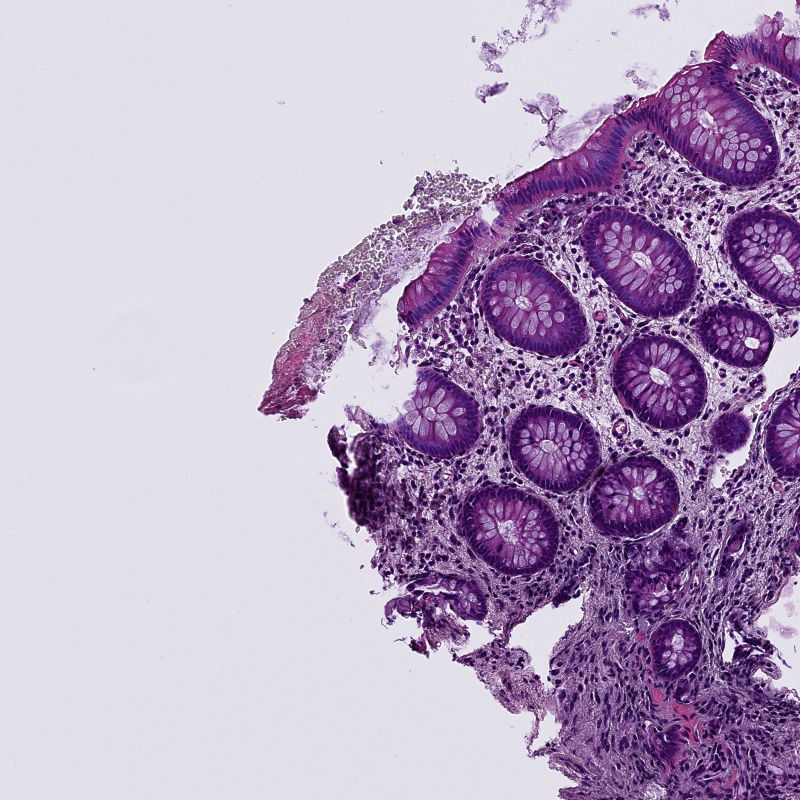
Colonic mucosa, H&E; the field is about 0.7 mm wide.
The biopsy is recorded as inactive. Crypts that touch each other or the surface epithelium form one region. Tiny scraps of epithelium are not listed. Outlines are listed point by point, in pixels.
Epithelium:
(799, 32) (785, 34) (776, 20) (743, 35) (717, 35) (702, 63) (609, 118) (579, 149) (509, 183) (493, 200) (491, 222) (470, 216) (434, 249) (399, 299) (398, 319) (412, 332) (438, 314) (474, 258) (524, 212) (556, 197) (610, 190) (639, 135) (659, 136) (702, 174) (745, 189) (769, 180) (781, 152) (769, 123) (739, 92) (737, 75) (764, 66) (799, 86)
(592, 217) (582, 231) (585, 259) (622, 303) (656, 320) (674, 317) (689, 305) (698, 274) (675, 237) (625, 209) (607, 208)
(740, 214) (728, 224) (722, 250) (736, 273) (775, 305) (799, 306) (799, 223) (763, 208)
(421, 369) (405, 411) (391, 423) (407, 444) (431, 457) (445, 460) (467, 453) (481, 432) (475, 400) (444, 375)
(495, 263) (486, 275) (480, 300) (496, 334) (546, 357) (576, 353) (586, 342) (589, 327) (585, 312) (563, 283) (527, 257) (510, 256)
(637, 338) (613, 362) (615, 393) (641, 421) (654, 428) (671, 431) (688, 424) (707, 400) (708, 382) (703, 367) (675, 339) (659, 334)
(700, 316) (696, 334) (703, 347) (716, 359) (745, 370) (768, 361) (775, 334) (768, 322) (755, 311) (739, 305) (716, 305)
(471, 492) (459, 514) (460, 531) (484, 562) (503, 574) (527, 577) (553, 561) (560, 527) (544, 500) (497, 485)
(523, 410) (508, 435) (508, 448) (519, 470) (539, 487) (558, 494) (585, 485) (602, 456) (591, 422) (551, 405)
(641, 454) (607, 469) (588, 505) (595, 527) (615, 537) (640, 536) (669, 525) (658, 536) (632, 542) (625, 551) (626, 596) (634, 613) (644, 618) (674, 599) (694, 566) (696, 552) (687, 519) (673, 520) (681, 499) (676, 477) (657, 458)
(736, 410) (723, 414) (710, 431) (710, 439) (715, 447) (729, 454) (744, 446) (752, 431) (748, 419)
(799, 389) (774, 412) (765, 438) (770, 465) (778, 474) (791, 479) (799, 478)
(385, 606) (388, 617) (394, 611) (403, 617) (453, 613) (464, 621) (480, 622) (487, 615) (490, 599) (470, 577) (430, 571) (405, 577) (405, 592)
(685, 620) (664, 623) (650, 642) (652, 667) (657, 676) (669, 683) (691, 672) (704, 649) (701, 635)
(746, 521) (739, 522) (728, 530) (728, 540) (718, 561) (718, 573) (721, 576) (737, 565) (747, 548) (751, 525)
(675, 724) (657, 731) (651, 738) (647, 749) (656, 767) (662, 772) (667, 772) (672, 768) (684, 751) (685, 743) (678, 726)
Epithelium makes up about 35% of the tissue, in 16 regions, 3 cut by the border.